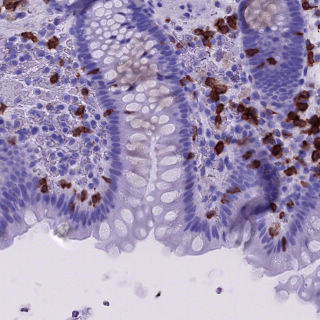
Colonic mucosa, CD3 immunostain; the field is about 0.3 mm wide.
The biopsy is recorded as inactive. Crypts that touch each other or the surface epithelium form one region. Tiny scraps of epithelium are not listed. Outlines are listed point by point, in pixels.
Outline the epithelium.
(44, 0) (74, 17) (77, 54) (106, 119) (108, 168) (102, 190) (89, 196) (55, 186) (7, 144) (0, 251) (43, 223) (63, 239) (92, 238) (113, 255) (150, 236) (180, 255) (238, 249) (261, 274) (289, 274) (286, 289) (319, 310) (319, 166) (284, 229) (271, 216) (280, 176) (251, 153) (231, 165) (217, 213) (207, 214) (197, 191) (194, 108) (178, 57) (144, 0)
(242, 0) (236, 19) (252, 83) (267, 103) (291, 110) (304, 64) (306, 16) (297, 0)
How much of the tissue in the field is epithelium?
About 55%.